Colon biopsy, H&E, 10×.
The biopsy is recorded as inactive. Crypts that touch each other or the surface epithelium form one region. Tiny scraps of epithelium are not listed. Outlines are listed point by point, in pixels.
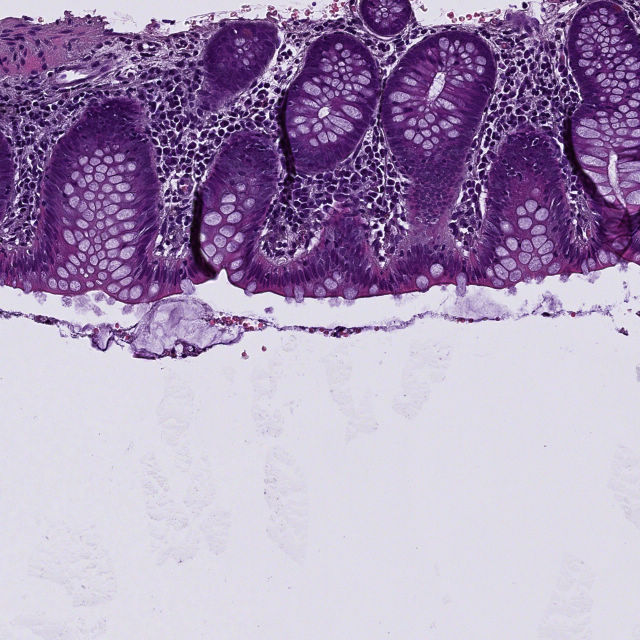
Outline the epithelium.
639,36 626,12 607,0 585,5 568,32 582,103 563,137 593,213 586,236 574,227 552,143 530,128 502,146 486,185 477,244 460,248 448,234 448,219 495,87 492,50 466,30 432,35 404,56 381,93 369,50 337,32 311,46 281,99 283,151 309,173 333,167 361,140 380,98 386,139 408,180 409,233 396,257 382,264 364,224 346,213 328,222 311,250 289,262 269,260 260,235 279,164 268,138 256,132 235,135 198,189 187,254 160,253 161,188 143,114 133,100 113,98 90,106 59,141 33,238 11,249 0,245 0,285 69,298 103,292 129,306 157,308 223,270 250,295 353,302 441,286 509,289 528,280 639,266
273,25 263,20 239,20 210,40 203,54 205,83 197,103 200,114 218,110 264,73 279,45 279,34
360,14 364,22 374,33 381,36 393,36 403,30 412,17 412,6 408,0 362,0
0,132 0,222 12,201 16,175 13,155
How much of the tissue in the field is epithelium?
About 55%.